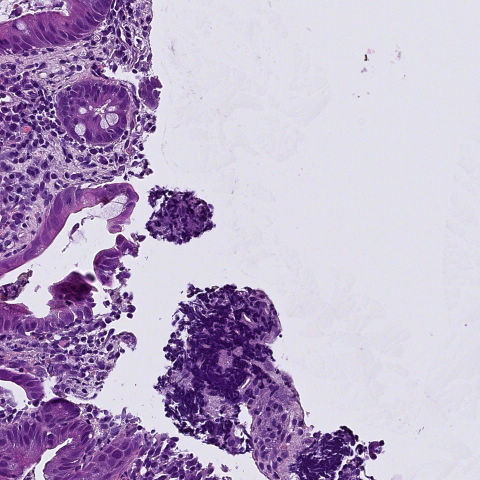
Colonic mucosa, H&E; the field is about 0.4 mm wide.
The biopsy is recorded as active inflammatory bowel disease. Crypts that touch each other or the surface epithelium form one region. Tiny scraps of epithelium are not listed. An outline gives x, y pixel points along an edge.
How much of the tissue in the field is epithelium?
About 25%.
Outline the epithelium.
(112, 0) (58, 0) (55, 11) (1, 22) (0, 55) (21, 55) (76, 43) (100, 26)
(60, 93) (59, 119) (77, 141) (104, 145) (116, 141) (126, 130) (131, 101) (120, 86) (85, 78)
(138, 194) (127, 183) (113, 183) (102, 187) (73, 186) (56, 197) (31, 242) (21, 252) (0, 260) (0, 280) (6, 274) (39, 257) (62, 231) (71, 214) (79, 213) (86, 208) (116, 204) (120, 210) (109, 220) (108, 226) (109, 231) (116, 235) (116, 245) (101, 251) (94, 261) (94, 270) (100, 282) (107, 286) (111, 285) (127, 247) (122, 230) (136, 207)
(0, 368) (0, 381) (20, 387) (38, 407) (31, 418) (0, 429) (0, 479) (19, 479) (48, 450) (55, 454) (45, 465) (45, 479) (113, 479) (138, 451) (138, 437) (120, 436) (88, 459) (93, 429) (78, 407) (61, 397) (45, 401) (39, 380)
(93, 289) (81, 277) (70, 276) (53, 289) (50, 312) (40, 317) (23, 304) (0, 303) (0, 334) (36, 338) (63, 330) (91, 300)